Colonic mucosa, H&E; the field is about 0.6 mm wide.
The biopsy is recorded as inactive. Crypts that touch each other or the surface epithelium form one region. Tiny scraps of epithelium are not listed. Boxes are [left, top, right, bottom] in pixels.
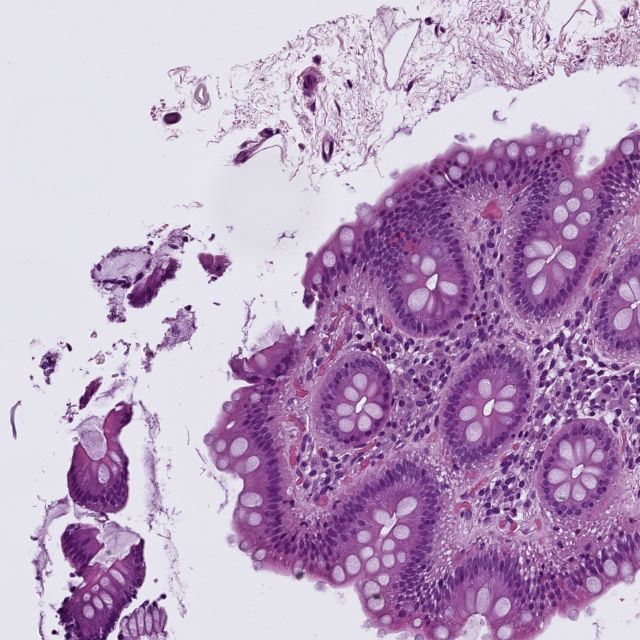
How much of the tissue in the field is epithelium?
About 55%.
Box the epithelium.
[198, 253, 230, 278]
[205, 131, 639, 639]
[592, 245, 639, 360]
[127, 259, 178, 309]
[310, 353, 393, 450]
[67, 400, 133, 514]
[59, 522, 168, 639]